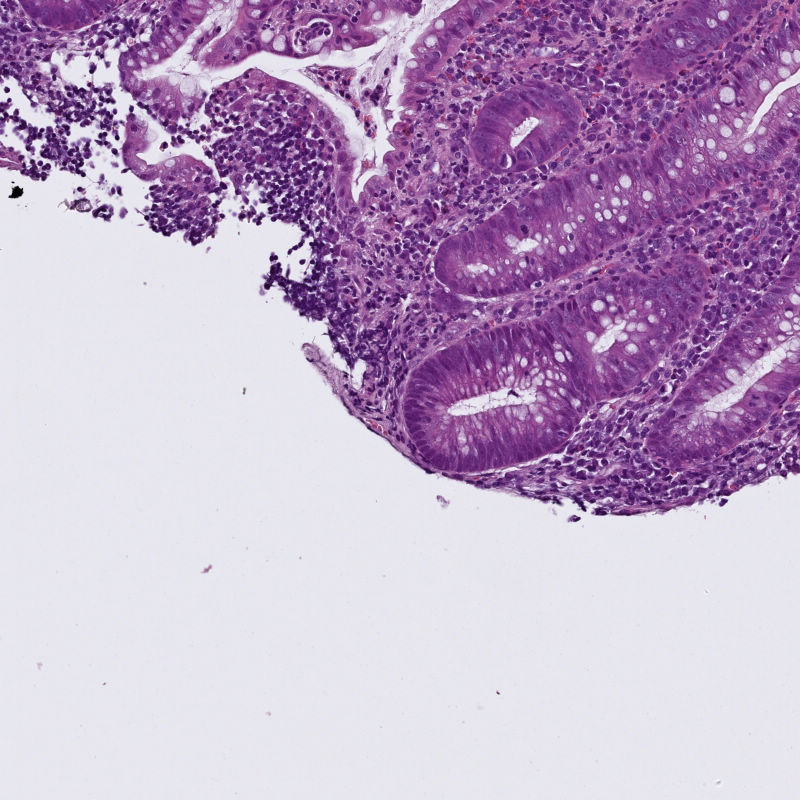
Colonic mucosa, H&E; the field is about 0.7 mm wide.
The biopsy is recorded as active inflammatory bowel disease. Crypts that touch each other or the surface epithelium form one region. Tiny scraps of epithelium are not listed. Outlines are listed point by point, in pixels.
Epithelium makes up about 40% of the tissue, in 9 regions, 6 cut by the border.
Epithelium:
(18, 0) (31, 18) (46, 26) (66, 30) (90, 24) (122, 0)
(120, 84) (142, 109) (168, 122) (189, 119) (206, 100) (248, 85) (274, 90) (279, 96) (301, 102) (334, 145) (338, 165) (336, 193) (341, 206) (355, 216) (375, 206) (391, 187) (397, 169) (408, 155) (434, 75) (465, 37) (512, 0) (459, 0) (435, 18) (417, 38) (404, 68) (400, 119) (388, 137) (391, 149) (383, 156) (379, 172) (363, 186) (356, 199) (352, 188) (359, 183) (355, 177) (358, 162) (345, 126) (324, 100) (305, 86) (276, 77) (257, 66) (248, 67) (209, 90) (196, 86) (185, 91) (167, 76) (144, 78) (143, 74) (164, 63) (191, 38) (194, 39) (192, 52) (204, 68) (213, 70) (235, 66) (262, 52) (300, 60) (369, 47) (386, 35) (379, 27) (381, 24) (415, 17) (423, 0) (359, 0) (362, 11) (358, 15) (341, 15) (333, 11) (320, 18) (316, 14) (307, 14) (281, 26) (272, 25) (269, 15) (285, 0) (175, 0) (149, 38) (131, 46) (120, 56)
(128, 118) (122, 159) (127, 169) (138, 179) (148, 183) (197, 185) (211, 180) (213, 175) (211, 169) (192, 156) (179, 155) (157, 163) (148, 163) (139, 154) (145, 153) (151, 144) (149, 127) (142, 119) (134, 115)
(799, 0) (736, 70) (679, 113) (649, 152) (580, 166) (451, 236) (434, 260) (438, 279) (478, 299) (518, 295) (586, 267) (721, 189) (767, 175) (799, 139) (799, 83) (749, 129) (766, 97) (799, 71)
(576, 100) (542, 81) (529, 81) (491, 100) (470, 138) (477, 163) (497, 174) (520, 173) (553, 157) (577, 133) (582, 112)
(770, 0) (685, 0) (636, 48) (634, 72) (655, 82) (694, 64) (733, 37)
(0, 142) (0, 167) (21, 170) (24, 156) (18, 151) (15, 151) (12, 147) (6, 148)
(703, 262) (679, 254) (657, 269) (610, 275) (538, 319) (475, 328) (411, 375) (403, 399) (405, 425) (424, 460) (445, 472) (476, 473) (560, 449) (596, 404) (645, 376) (698, 314) (708, 283); excluding (507, 390) (506, 403) (504, 405) (499, 405) (496, 407) (493, 406) (488, 409) (469, 414) (454, 415) (450, 412) (450, 410) (458, 403) (498, 392) (502, 389)
(799, 242) (780, 278) (653, 422) (647, 445) (677, 468) (729, 450) (799, 387); excluding (784, 350) (784, 356) (768, 372) (759, 377) (746, 390) (739, 400) (723, 410) (711, 410) (709, 408) (709, 404) (713, 400) (737, 386) (748, 372) (764, 357) (768, 356) (772, 351) (775, 351) (778, 348) (782, 348)